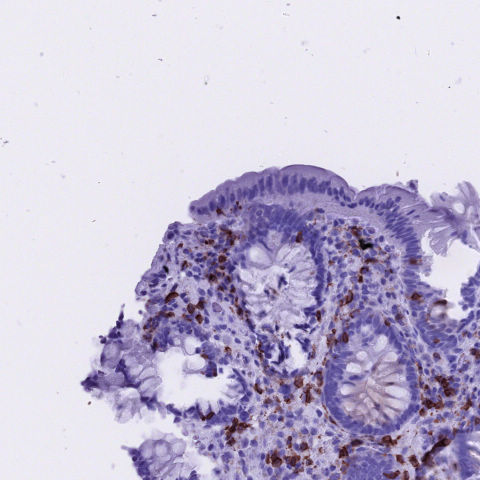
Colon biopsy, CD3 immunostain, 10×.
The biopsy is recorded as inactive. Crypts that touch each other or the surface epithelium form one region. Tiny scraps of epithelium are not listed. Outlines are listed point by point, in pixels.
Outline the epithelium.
190,203 188,213 197,223 224,217 239,220 234,291 245,317 269,332 301,329 323,303 326,270 321,237 303,214 287,205 292,201 360,217 387,236 400,253 401,283 414,326 430,348 448,353 471,329 479,261 459,290 458,305 466,313 459,318 448,313 455,305 446,291 421,278 431,274 433,255 445,256 456,240 479,252 479,195 467,181 457,185 456,195 433,193 427,201 416,179 405,185 357,189 323,167 292,164 247,172
252,399 248,382 235,368 226,377 230,382 225,385 222,396 214,402 197,400 189,406 178,407 161,399 159,364 169,352 186,357 182,372 187,376 213,379 219,375 221,350 203,330 182,318 167,323 145,342 136,337 138,328 134,322 122,321 108,330 99,357 90,363 90,371 80,381 83,391 112,403 120,419 148,411 221,424
162,272 145,272 137,284 137,292 139,295 144,298 148,298 151,296 164,277 164,274
368,309 343,325 324,363 321,397 348,431 386,436 416,413 420,377 395,327
129,450 142,479 203,479 186,460 187,447 178,437 151,437
344,470 344,479 402,479 400,469 391,456 372,451 354,456
479,390 475,413 456,436 455,467 460,479 479,479
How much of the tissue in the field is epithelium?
About 50%.